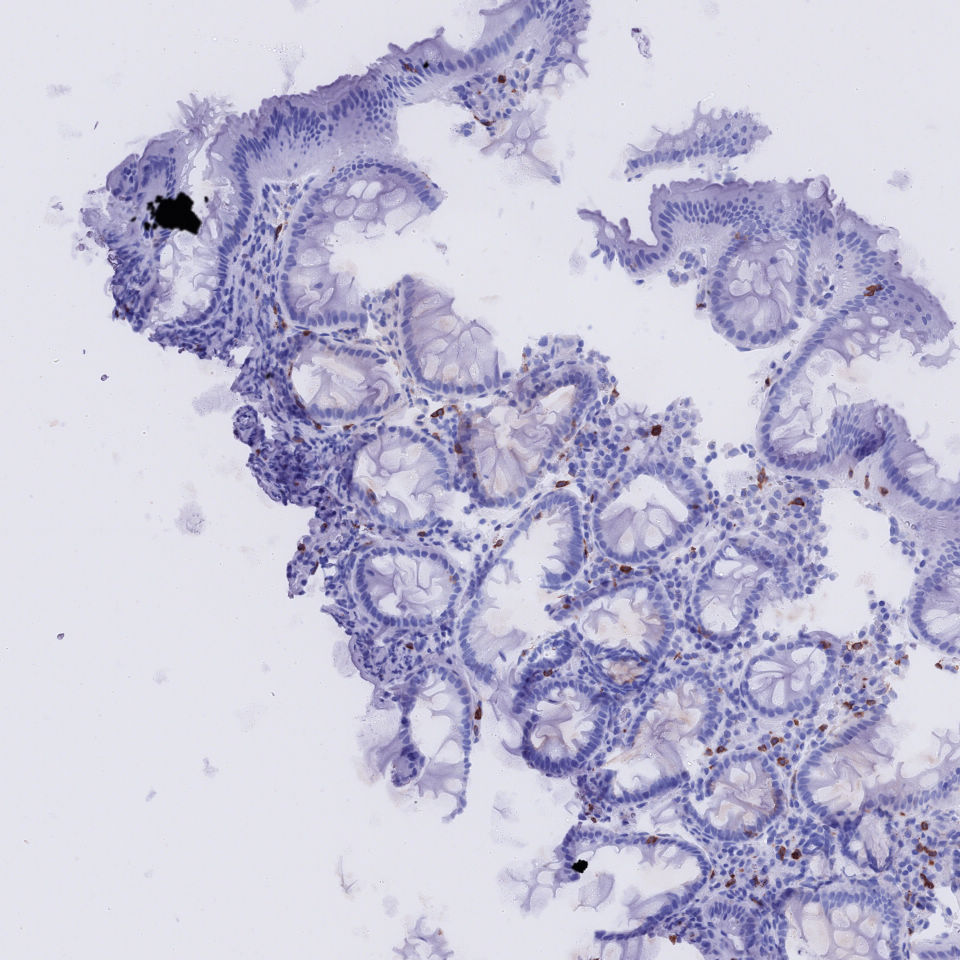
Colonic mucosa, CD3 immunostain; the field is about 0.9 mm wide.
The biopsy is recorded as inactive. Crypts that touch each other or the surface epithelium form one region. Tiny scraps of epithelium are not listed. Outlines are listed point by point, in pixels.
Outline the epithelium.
(590, 0) (510, 0) (483, 13) (482, 33) (467, 49) (439, 34) (408, 48) (394, 46) (363, 76) (272, 98) (229, 116) (213, 133) (177, 128) (127, 155) (105, 178) (105, 202) (84, 205) (78, 218) (107, 245) (145, 259) (149, 285) (135, 330) (163, 343) (177, 329) (208, 319) (223, 299) (261, 181) (295, 178) (315, 167) (322, 175) (286, 233) (280, 298) (289, 317) (307, 327) (364, 327) (369, 319) (355, 283) (331, 267) (337, 225) (352, 221) (365, 230) (384, 225) (398, 210) (414, 223) (447, 198) (396, 151) (399, 112) (429, 103) (440, 87) (491, 69) (527, 45) (541, 51) (533, 91) (560, 90) (569, 66) (584, 67) (580, 47); excluding (187, 275) (189, 277) (192, 290) (198, 297) (193, 302) (187, 299) (182, 300) (180, 303) (182, 309) (179, 312) (175, 312) (173, 307) (176, 297) (176, 283) (182, 275); excluding (159, 197) (159, 231) (152, 245) (152, 248) (148, 251) (142, 238) (142, 234) (139, 228) (139, 221) (147, 200) (150, 197); excluding (202, 151) (206, 160) (206, 164) (202, 171) (202, 189) (204, 191) (203, 202) (196, 206) (190, 191) (189, 175) (194, 168) (194, 160) (196, 156)
(505, 110) (487, 128) (488, 142) (480, 152) (484, 155) (496, 152) (504, 160) (513, 158) (519, 164) (517, 170) (539, 181) (548, 180) (552, 184) (558, 184) (560, 179) (556, 170) (533, 152) (535, 143) (545, 137) (541, 134) (545, 127) (541, 116) (538, 115) (534, 119) (532, 115) (535, 109) (530, 106)
(765, 132) (745, 113) (731, 113) (725, 109) (718, 114) (713, 111) (698, 112) (690, 127) (677, 134) (664, 133) (647, 146) (631, 145) (624, 173) (629, 178) (635, 178) (657, 169) (672, 169) (687, 163) (697, 167) (711, 163) (720, 168) (736, 157) (751, 153)
(581, 209) (581, 218) (596, 227) (593, 256) (601, 255) (608, 268) (616, 260) (633, 277) (660, 272) (685, 246) (708, 245) (712, 323) (739, 347) (776, 345) (798, 331) (815, 268) (825, 262) (842, 266) (833, 306) (766, 395) (757, 445) (771, 466) (841, 477) (864, 464) (865, 478) (912, 522) (926, 552) (927, 568) (908, 601) (909, 620) (930, 647) (959, 658) (959, 470) (956, 479) (941, 476) (906, 420) (872, 400) (836, 404) (827, 428) (816, 432) (822, 415) (813, 400) (813, 373) (824, 376) (838, 362) (850, 366) (880, 352) (895, 335) (919, 351) (951, 331) (938, 299) (905, 272) (897, 232) (838, 201) (822, 177) (673, 180) (650, 196) (651, 241) (634, 238) (627, 222)
(277, 356) (274, 392) (286, 413) (301, 421) (352, 422) (399, 399) (386, 361) (372, 349) (304, 333); excluding (303, 366) (312, 368) (313, 375) (318, 379) (317, 389) (308, 399) (298, 392) (293, 380) (293, 373) (299, 371)
(410, 274) (398, 283) (400, 333) (416, 381) (433, 393) (495, 398) (460, 419) (455, 450) (463, 481) (444, 449) (408, 426) (382, 425) (349, 448) (341, 471) (346, 494) (398, 536) (444, 523) (451, 496) (463, 485) (481, 508) (518, 505) (551, 470) (598, 394) (580, 367) (545, 379) (518, 378) (504, 367) (487, 328) (464, 320) (453, 297); excluding (407, 471) (411, 471) (416, 475) (416, 481) (410, 494) (417, 505) (423, 510) (421, 515) (415, 517) (411, 516) (410, 508) (404, 500) (386, 489) (386, 484) (394, 476)
(556, 490) (523, 515) (476, 573) (467, 591) (458, 643) (465, 666) (480, 689) (490, 691) (488, 703) (516, 738) (513, 744) (503, 740) (502, 746) (543, 776) (565, 779) (584, 767) (598, 749) (618, 704) (612, 695) (584, 681) (551, 679) (549, 674) (573, 655) (583, 655) (619, 695) (636, 694) (668, 653) (675, 619) (662, 590) (647, 580) (586, 590) (553, 606) (549, 617) (562, 626) (524, 651) (515, 665) (499, 667) (526, 639) (516, 628) (496, 634) (484, 619) (489, 609) (497, 607) (487, 591) (490, 581) (498, 581) (493, 571) (501, 567) (506, 584) (518, 579) (514, 561) (506, 556) (516, 541) (528, 537) (542, 519) (556, 526) (555, 552) (547, 558) (558, 565) (543, 565) (540, 586) (548, 592) (559, 591) (578, 576) (584, 561) (580, 503) (572, 493); excluding (616, 600) (626, 600) (632, 612) (638, 618) (638, 621) (641, 625) (641, 632) (636, 645) (626, 638) (621, 639) (615, 645) (610, 644) (607, 637) (607, 621) (604, 621) (603, 619) (607, 618) (614, 622) (618, 620) (619, 617) (617, 613) (611, 608) (612, 604)
(672, 458) (647, 454) (637, 459) (597, 503) (593, 532) (613, 560) (638, 564) (675, 551) (703, 523) (704, 490); excluding (616, 501) (624, 491) (628, 490) (643, 475) (663, 484) (683, 505) (686, 510) (686, 515) (683, 519) (680, 519) (669, 508) (661, 504) (648, 503) (643, 508) (637, 509) (631, 505) (617, 506)
(358, 561) (354, 582) (360, 603) (385, 628) (427, 629) (455, 616) (463, 578) (443, 552) (376, 545)
(775, 547) (750, 537) (732, 537) (717, 550) (698, 578) (692, 598) (693, 623) (702, 636) (719, 644) (733, 643) (767, 606) (795, 599) (791, 564); excluding (706, 609) (712, 604) (717, 604) (730, 614) (736, 621) (736, 624) (729, 629) (726, 623) (722, 621) (720, 628) (718, 630) (715, 630) (713, 627) (716, 624) (716, 622) (709, 621) (705, 616)
(840, 640) (823, 630) (801, 632) (755, 655) (740, 684) (752, 709) (762, 717) (782, 719) (818, 708) (834, 683) (838, 658) (847, 653)
(429, 659) (407, 682) (389, 687) (397, 726) (373, 750) (378, 773) (388, 773) (396, 788) (421, 781) (437, 797) (454, 795) (457, 808) (452, 818) (467, 804) (470, 755) (480, 734) (482, 709) (460, 673); excluding (418, 704) (426, 704) (433, 718) (445, 716) (451, 721) (446, 742) (458, 748) (461, 753) (459, 761) (426, 760) (413, 736) (411, 714)
(709, 673) (691, 666) (673, 671) (658, 683) (619, 747) (624, 759) (650, 759) (658, 773) (652, 778) (637, 774) (634, 785) (627, 787) (618, 780) (618, 772) (608, 768) (596, 785) (600, 800) (637, 804) (661, 798) (690, 779) (683, 745) (707, 746) (721, 717) (722, 692)
(758, 751) (733, 752) (719, 761) (696, 797) (682, 803) (681, 813) (721, 842) (755, 838) (781, 815) (785, 803) (777, 769)
(888, 688) (865, 694) (864, 710) (813, 749) (796, 777) (807, 809) (838, 831) (844, 858) (875, 873) (894, 863) (896, 816) (924, 814) (953, 804) (959, 795) (959, 724) (956, 733) (938, 736) (943, 752) (938, 764) (913, 776) (898, 771) (889, 780) (879, 778) (878, 769) (894, 758) (894, 746) (882, 735) (894, 724) (888, 713) (894, 693); excluding (862, 791) (862, 797) (858, 802) (856, 802) (851, 796) (843, 797) (837, 795) (830, 798) (823, 798) (820, 796) (821, 791) (830, 788) (837, 788) (843, 782) (846, 783) (851, 789) (858, 787)
(575, 824) (552, 851) (551, 859) (534, 866) (530, 878) (525, 881) (528, 891) (521, 906) (527, 910) (535, 888) (550, 888) (554, 898) (557, 888) (580, 879) (597, 851) (604, 847) (618, 851) (637, 850) (641, 862) (651, 866) (663, 862) (667, 866) (681, 868) (687, 861) (692, 861) (698, 869) (693, 878) (674, 888) (632, 900) (627, 905) (628, 927) (623, 930) (596, 930) (592, 936) (592, 952) (578, 959) (643, 959) (645, 942) (652, 939) (661, 924) (689, 904) (705, 886) (710, 864) (700, 849) (683, 839)
(900, 897) (874, 876) (851, 888) (789, 888) (772, 906) (778, 955) (790, 959) (788, 939) (797, 933) (804, 940) (805, 921) (815, 917) (823, 922) (828, 939) (822, 959) (904, 959)
(708, 904) (702, 911) (707, 934) (718, 951) (734, 956) (752, 953) (759, 941) (757, 921) (742, 904) (726, 899) (717, 899)
(959, 936) (944, 932) (931, 939) (917, 942) (912, 950) (917, 959) (959, 959)
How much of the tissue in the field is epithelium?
About 60%.